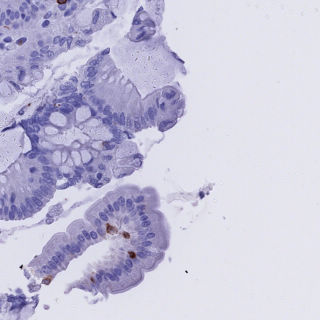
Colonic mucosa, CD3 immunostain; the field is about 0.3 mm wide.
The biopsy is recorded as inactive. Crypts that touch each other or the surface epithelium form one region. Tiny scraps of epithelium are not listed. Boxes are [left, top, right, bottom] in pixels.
Epithelium makes up about 75% of the tissue, in 2 regions, 1 cut by the border.
Epithelium:
[0, 0, 186, 222]
[29, 183, 171, 298]